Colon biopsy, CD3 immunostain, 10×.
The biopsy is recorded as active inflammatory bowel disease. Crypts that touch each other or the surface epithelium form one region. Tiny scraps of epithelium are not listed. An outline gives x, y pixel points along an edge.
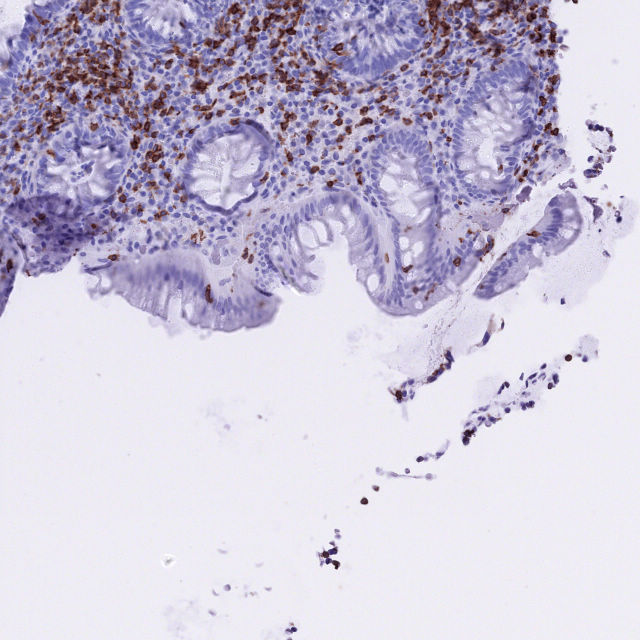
Epithelium:
(70, 0) (32, 0) (24, 9) (22, 24) (15, 23) (8, 29) (0, 28) (0, 108) (9, 96) (16, 74) (33, 42)
(114, 129) (96, 122) (76, 123) (45, 151) (35, 172) (35, 192) (47, 211) (59, 218) (81, 218) (117, 191) (128, 150)
(488, 247) (483, 230) (469, 221) (443, 230) (445, 210) (431, 144) (421, 132) (395, 126) (377, 137) (366, 164) (370, 189) (388, 222) (391, 258) (367, 207) (353, 195) (337, 192) (256, 211) (243, 229) (241, 259) (230, 291) (217, 288) (200, 261) (178, 253) (142, 262) (101, 263) (88, 274) (97, 278) (93, 294) (120, 296) (163, 322) (179, 300) (179, 315) (188, 326) (233, 332) (266, 326) (280, 303) (273, 291) (277, 286) (310, 288) (317, 277) (310, 267) (314, 251) (335, 241) (330, 219) (342, 224) (357, 280) (369, 299) (391, 316) (417, 316) (457, 294); excluding (384, 175) (391, 177) (398, 187) (401, 187) (405, 182) (409, 182) (416, 187) (416, 189) (406, 197) (416, 209) (416, 214) (414, 216) (408, 215) (405, 211) (398, 212) (395, 209) (397, 203) (405, 201) (404, 196) (395, 190) (388, 192) (381, 188) (380, 182)
(124, 10) (142, 38) (156, 46) (184, 48) (209, 31) (226, 0) (124, 0)
(251, 119) (212, 126) (190, 146) (178, 179) (182, 195) (224, 216) (251, 205) (267, 180) (273, 156) (268, 131)
(315, 34) (325, 60) (356, 77) (384, 77) (426, 37) (417, 0) (319, 0)
(525, 59) (506, 62) (476, 80) (455, 113) (452, 162) (476, 201) (503, 198) (516, 187) (522, 150) (535, 131) (537, 72); excluding (483, 128) (489, 128) (494, 137) (493, 157) (498, 165) (496, 169) (490, 165) (484, 165) (479, 159) (479, 148) (486, 137) (482, 132)
(576, 197) (565, 192) (552, 198) (537, 225) (513, 242) (481, 279) (474, 292) (478, 299) (489, 301) (516, 287) (530, 270) (560, 254) (579, 238) (585, 219)
Epithelium makes up about 40% of the tissue, in 8 regions, 3 cut by the border.